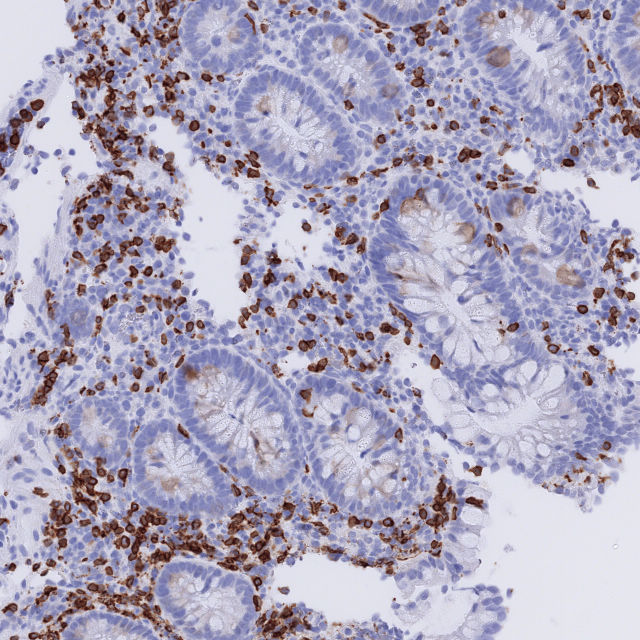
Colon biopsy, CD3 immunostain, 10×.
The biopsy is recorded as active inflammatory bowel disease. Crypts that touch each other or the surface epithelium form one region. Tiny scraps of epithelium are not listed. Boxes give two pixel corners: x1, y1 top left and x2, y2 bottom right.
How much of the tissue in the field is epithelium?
About 40%.
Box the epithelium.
x1=183 y1=0 x2=261 y2=74
x1=234 y1=68 x2=358 y2=188
x1=298 y1=24 x2=407 y2=124
x1=355 y1=0 x2=442 y2=25
x1=461 y1=0 x2=593 y2=143
x1=611 y1=0 x2=639 y2=97
x1=368 y1=172 x2=639 y2=511
x1=488 y1=187 x2=595 y2=301
x1=46 y1=296 x2=96 y2=347
x1=134 y1=348 x2=421 y2=518
x1=63 y1=395 x2=129 y2=465
x1=390 y1=480 x2=509 y2=639
x1=63 y1=611 x2=160 y2=639
x1=156 y1=561 x2=258 y2=639